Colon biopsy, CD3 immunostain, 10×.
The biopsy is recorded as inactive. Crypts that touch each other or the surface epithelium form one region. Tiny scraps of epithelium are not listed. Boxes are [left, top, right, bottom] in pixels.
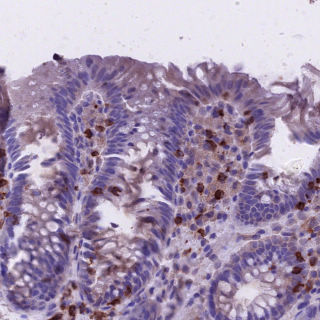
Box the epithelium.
[0, 54, 319, 312]
[207, 237, 306, 319]
[123, 300, 160, 319]
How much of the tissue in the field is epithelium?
About 65%.